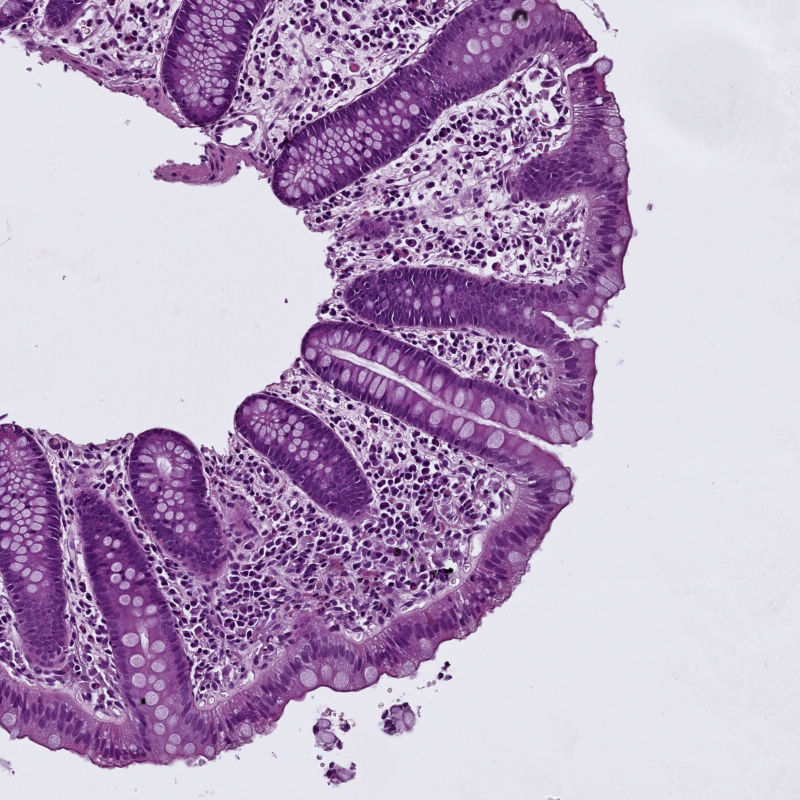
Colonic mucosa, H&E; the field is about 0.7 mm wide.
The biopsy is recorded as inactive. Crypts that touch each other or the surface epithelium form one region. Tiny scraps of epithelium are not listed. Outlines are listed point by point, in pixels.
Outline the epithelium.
(573, 13) (550, 0) (478, 0) (415, 62) (286, 140) (271, 187) (288, 192) (288, 206) (317, 204) (398, 159) (445, 111) (494, 88) (524, 62) (549, 56) (568, 74) (569, 134) (508, 181) (518, 201) (584, 200) (584, 240) (565, 280) (512, 283) (444, 266) (396, 266) (359, 276) (344, 292) (353, 312) (381, 326) (473, 328) (541, 351) (553, 370) (550, 392) (530, 399) (459, 376) (428, 352) (346, 321) (317, 323) (300, 347) (303, 361) (325, 383) (509, 476) (513, 507) (487, 532) (470, 574) (440, 598) (359, 640) (328, 626) (319, 609) (306, 611) (274, 665) (226, 700) (201, 706) (175, 620) (139, 544) (110, 501) (82, 489) (75, 508) (84, 560) (125, 707) (103, 719) (71, 696) (30, 686) (0, 667) (4, 730) (121, 768) (210, 760) (264, 733) (291, 701) (319, 688) (353, 693) (383, 675) (412, 673) (441, 644) (472, 633) (512, 593) (572, 500) (575, 483) (558, 457) (533, 440) (570, 446) (594, 426) (597, 344) (572, 337) (558, 323) (582, 332) (602, 322) (609, 301) (626, 287) (624, 259) (634, 232) (625, 123) (606, 83) (614, 64) (605, 56) (588, 63) (597, 44)
(0, 31) (20, 22) (31, 11) (37, 0) (0, 0)
(46, 24) (55, 32) (71, 26) (90, 0) (49, 0) (44, 14)
(274, 0) (182, 0) (161, 78) (190, 122) (203, 127) (226, 114) (253, 32)
(350, 232) (353, 239) (367, 238) (370, 240) (379, 240) (386, 237) (389, 234) (390, 229) (387, 223) (365, 219)
(0, 425) (0, 574) (26, 658) (50, 669) (62, 661) (69, 636) (60, 500) (41, 446) (22, 428)
(150, 429) (137, 438) (128, 463) (133, 498) (165, 551) (196, 575) (214, 578) (225, 568) (229, 552) (208, 498) (200, 454) (177, 431)
(239, 406) (234, 421) (242, 436) (320, 507) (351, 523) (367, 517) (370, 485) (340, 438) (318, 417) (269, 393) (249, 396)
(319, 718) (312, 727) (312, 732) (316, 738) (317, 745) (322, 747) (325, 751) (330, 751) (334, 747) (341, 749) (343, 744) (333, 732) (331, 721)
(325, 773) (325, 776) (329, 779) (330, 783) (338, 784) (345, 782) (354, 777) (355, 764) (352, 763) (348, 769) (345, 769) (331, 762)
(407, 702) (394, 704) (381, 714) (383, 724) (382, 730) (386, 734) (394, 735) (403, 731) (408, 732) (412, 729) (415, 722) (415, 714)
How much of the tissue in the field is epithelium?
About 50%.